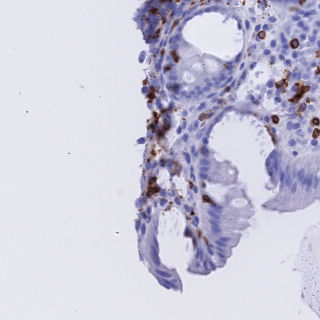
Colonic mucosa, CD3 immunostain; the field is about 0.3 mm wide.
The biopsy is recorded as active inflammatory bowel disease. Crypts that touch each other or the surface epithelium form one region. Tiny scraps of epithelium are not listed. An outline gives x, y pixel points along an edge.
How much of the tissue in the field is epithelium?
About 40%.
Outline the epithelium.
319,154 289,154 271,121 248,105 233,105 219,113 204,129 198,147 201,226 193,230 186,211 172,203 155,207 149,216 145,259 158,284 174,292 183,289 177,269 164,263 160,256 158,222 162,215 173,212 182,215 182,234 190,240 191,248 186,270 198,276 208,276 227,264 255,216 254,200 239,178 238,167 231,160 218,160 219,152 210,146 215,126 229,120 231,112 236,117 256,121 271,139 273,148 265,157 263,167 268,178 265,189 272,195 262,204 264,211 293,213 319,202
226,5 215,3 190,11 168,42 164,67 166,88 171,96 181,103 200,101 212,92 222,89 235,76 243,61 245,51 242,49 232,57 223,59 201,52 183,34 187,23 196,16 219,13 223,16 223,22 226,23 230,19 236,22 236,28 241,32 239,41 245,45 248,42 245,22 235,10